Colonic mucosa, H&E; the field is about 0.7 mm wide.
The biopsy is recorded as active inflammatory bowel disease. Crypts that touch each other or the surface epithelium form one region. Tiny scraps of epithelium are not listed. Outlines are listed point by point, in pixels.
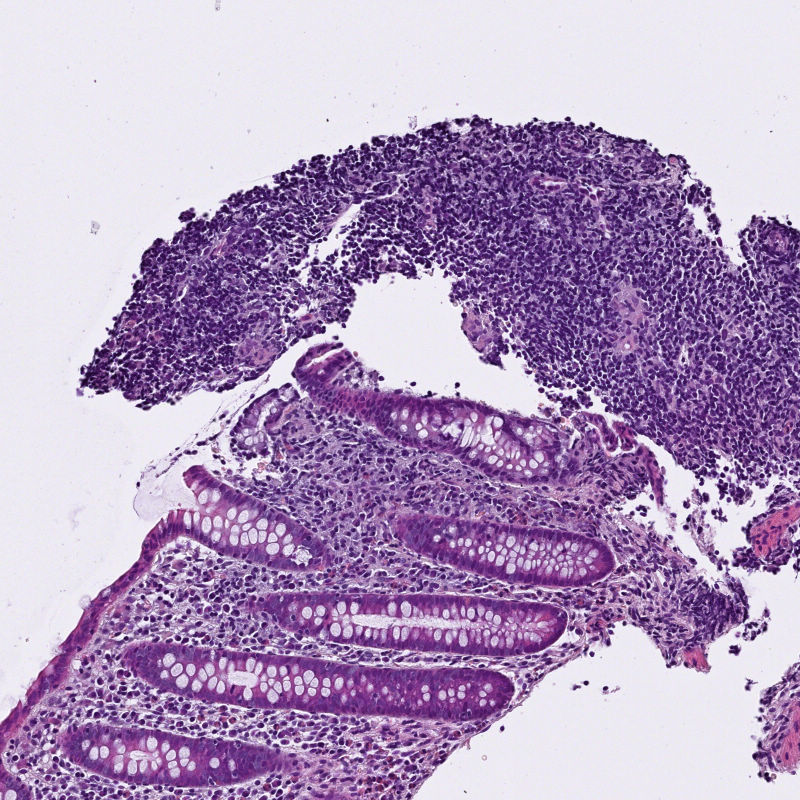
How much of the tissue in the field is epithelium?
About 25%.
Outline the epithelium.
291,383 268,390 244,410 230,432 233,452 248,459 258,454 262,457 269,452 284,410 299,398
295,365 293,375 317,404 359,417 404,446 451,454 497,481 560,486 579,471 569,436 542,418 467,399 421,399 343,385 337,374 351,354 337,343 311,347
325,543 284,514 224,484 204,466 190,467 183,479 194,506 171,510 146,535 137,560 88,604 57,654 0,724 0,799 32,799 29,788 6,769 7,743 40,701 67,680 73,661 91,640 107,608 150,569 169,543 195,540 230,558 296,573 329,564 332,554
251,606 291,632 340,645 498,659 551,646 568,620 552,604 447,594 276,593
395,527 408,547 428,558 512,584 586,587 605,578 616,563 606,544 567,530 405,514
62,740 67,756 83,768 140,786 224,787 299,768 291,755 264,746 87,724 70,729
124,654 137,675 163,692 247,709 460,723 498,713 514,692 508,677 490,669 355,666 142,642